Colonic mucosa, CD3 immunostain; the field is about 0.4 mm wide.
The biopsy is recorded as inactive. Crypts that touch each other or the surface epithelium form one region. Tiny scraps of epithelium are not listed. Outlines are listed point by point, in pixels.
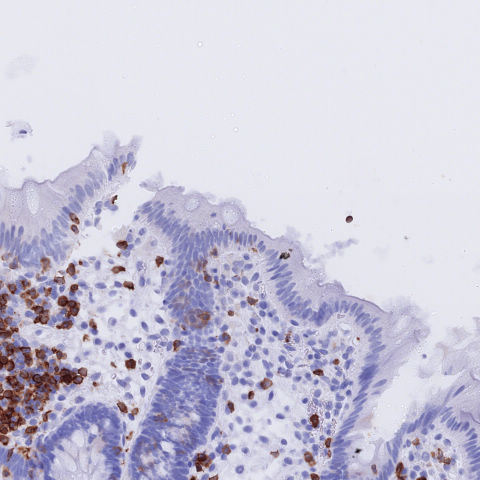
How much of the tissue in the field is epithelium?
About 50%.
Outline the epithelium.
138,136 125,146 114,136 106,137 102,146 95,145 87,158 54,180 39,182 27,177 15,188 0,177 2,259 14,269 50,272 66,264 91,204 135,167
145,181 155,194 137,207 136,214 165,248 163,304 182,340 145,406 128,459 128,479 189,479 193,455 207,441 223,386 221,357 210,341 215,299 209,266 228,252 250,254 257,260 272,297 286,315 315,328 332,322 345,325 359,342 360,365 350,408 316,479 390,479 405,441 438,429 455,441 465,478 479,479 479,396 471,394 466,382 458,381 422,405 412,405 389,439 370,439 365,445 362,431 373,428 375,400 427,335 429,326 418,306 400,298 381,307 350,294 339,281 327,279 323,257 313,258 292,227 284,235 271,237 246,217 246,209 235,198 213,203 210,193 165,187 159,175
120,417 105,404 92,403 65,420 32,455 0,445 0,479 121,479